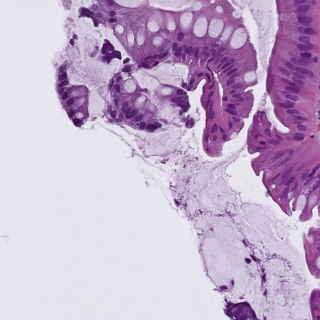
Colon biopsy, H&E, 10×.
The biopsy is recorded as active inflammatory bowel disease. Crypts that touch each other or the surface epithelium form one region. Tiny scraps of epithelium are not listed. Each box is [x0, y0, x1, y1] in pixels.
Epithelium:
[56, 60, 91, 126]
[79, 0, 259, 157]
[247, 0, 319, 280]
Epithelium makes up about 55% of the tissue, in 3 regions, 2 cut by the border.